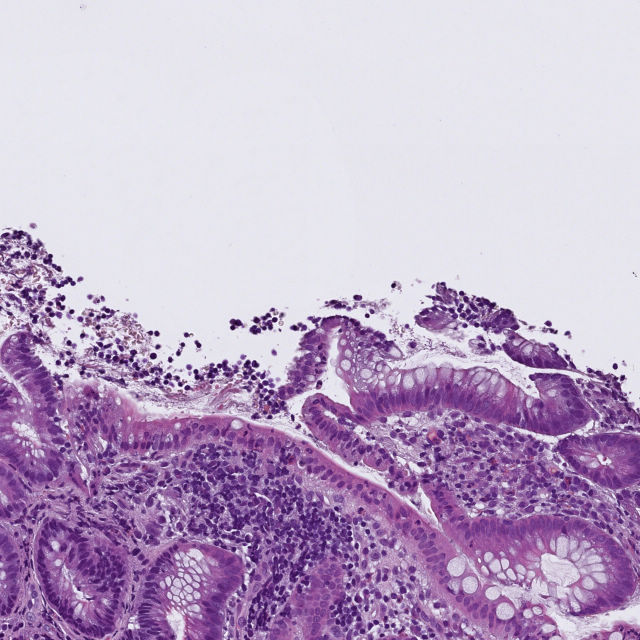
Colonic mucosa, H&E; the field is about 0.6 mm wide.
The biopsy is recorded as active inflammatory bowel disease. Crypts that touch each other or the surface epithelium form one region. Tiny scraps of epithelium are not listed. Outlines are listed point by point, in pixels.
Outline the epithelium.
637,585 626,552 590,523 550,515 472,517 439,476 407,470 386,449 358,435 359,429 402,412 458,410 542,435 565,435 558,449 577,473 611,490 635,484 639,438 603,432 574,435 591,414 564,373 566,362 557,350 523,336 508,310 494,314 486,327 504,336 500,345 509,357 536,370 530,376 536,395 486,367 402,367 405,358 395,342 345,315 324,319 303,337 300,355 278,390 286,401 318,382 336,339 335,365 349,403 316,393 305,400 301,419 348,464 374,470 402,495 422,490 435,521 305,440 233,415 151,418 107,386 58,386 38,354 39,339 29,331 15,333 0,350 0,362 15,381 0,374 0,455 37,487 55,483 68,455 86,453 98,440 132,455 169,454 200,442 225,441 306,473 337,503 364,507 380,529 408,548 454,607 502,639 566,639 549,613 551,606 569,619 588,618 622,607; excluding 577,573 576,579 567,586 567,590 562,596 550,592 543,594 539,601 534,601 524,596 514,599 505,592 511,588 521,588 530,591 535,582 544,583 547,578 543,569 543,558 545,556 553,556 568,562
414,315 416,325 432,333 452,329 457,323 455,310 444,304 424,307
0,462 0,518 7,520 27,506 29,497 20,479
0,528 0,616 4,617 16,607 23,585 21,560 15,544
52,519 42,526 35,542 42,590 67,624 86,636 102,638 114,631 130,585 127,557 113,543
241,560 189,539 168,545 144,572 133,624 117,639 223,639 227,601 244,575
340,568 324,565 311,576 309,584 300,588 280,613 266,639 322,639 330,610 343,593
639,626 617,622 608,630 596,631 582,639 639,639
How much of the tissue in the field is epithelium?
About 45%.